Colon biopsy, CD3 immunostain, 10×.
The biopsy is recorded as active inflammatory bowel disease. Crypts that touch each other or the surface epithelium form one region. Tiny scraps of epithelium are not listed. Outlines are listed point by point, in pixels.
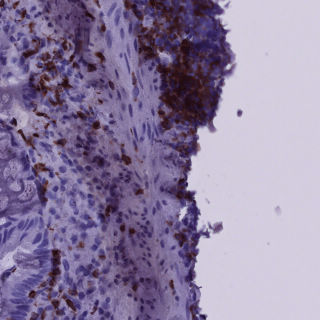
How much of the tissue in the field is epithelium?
About 10%.
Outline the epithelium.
0,119 0,319 30,319 54,259 47,193 18,137